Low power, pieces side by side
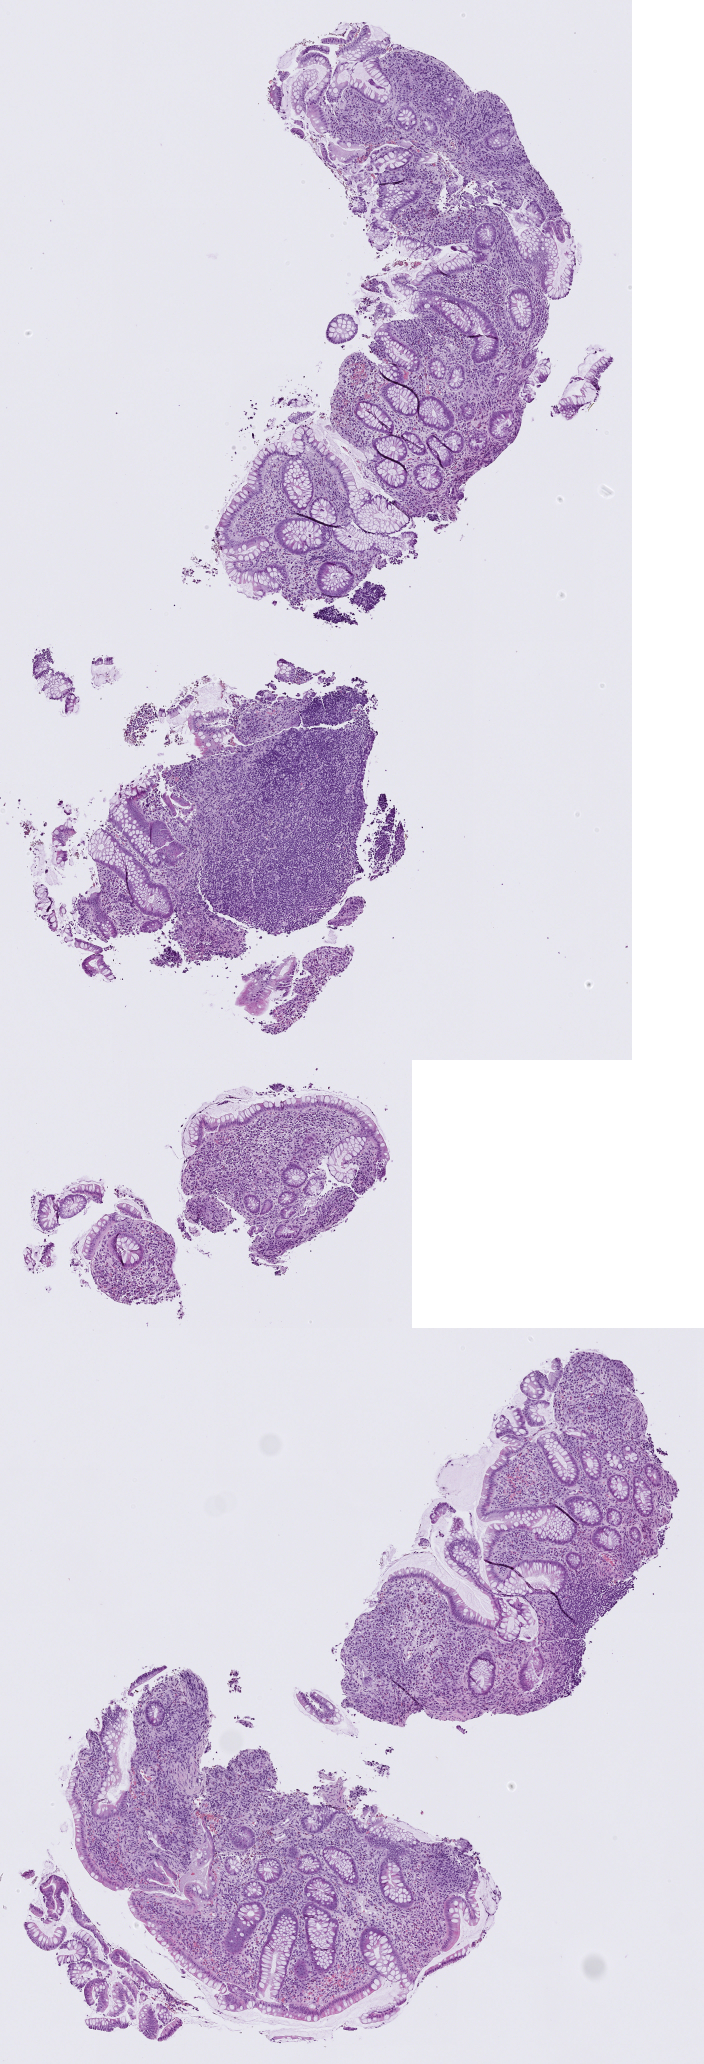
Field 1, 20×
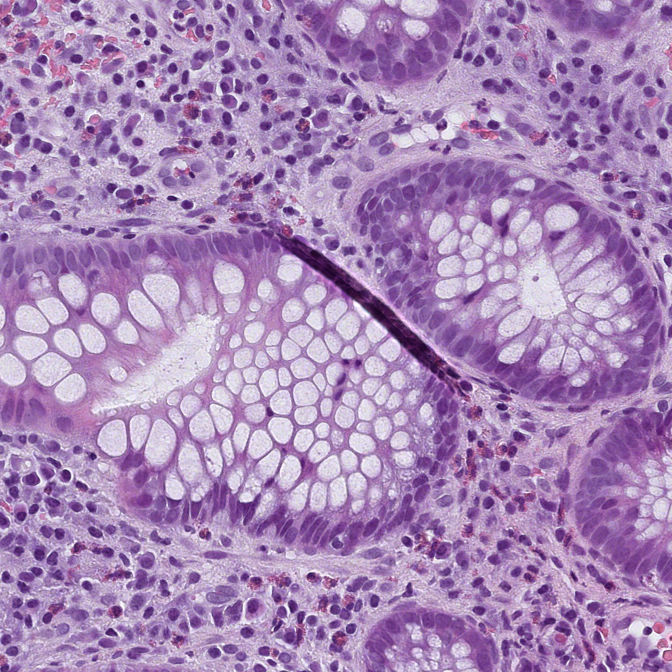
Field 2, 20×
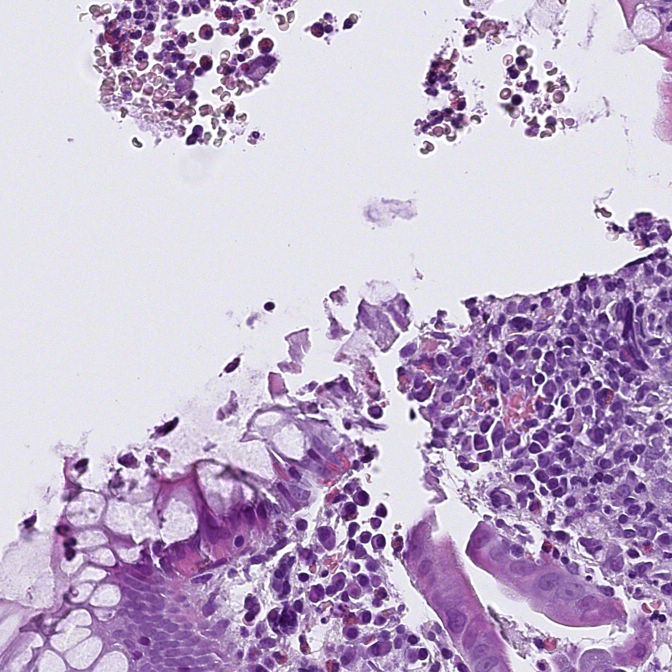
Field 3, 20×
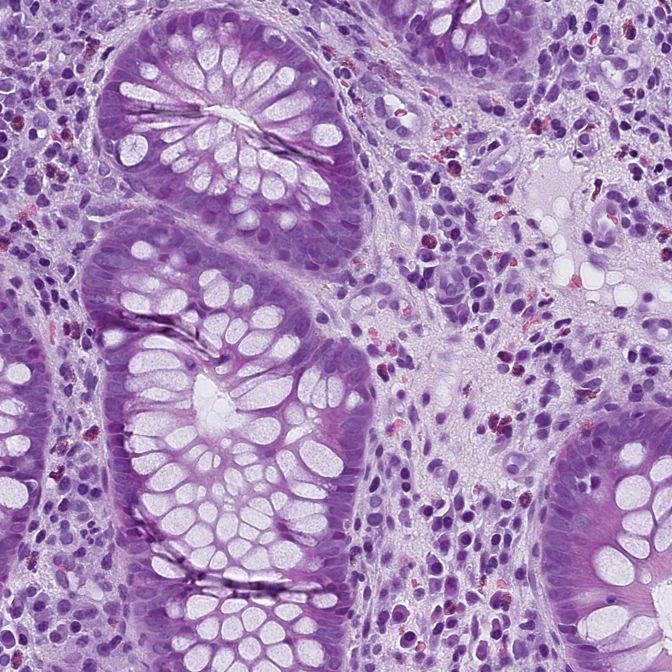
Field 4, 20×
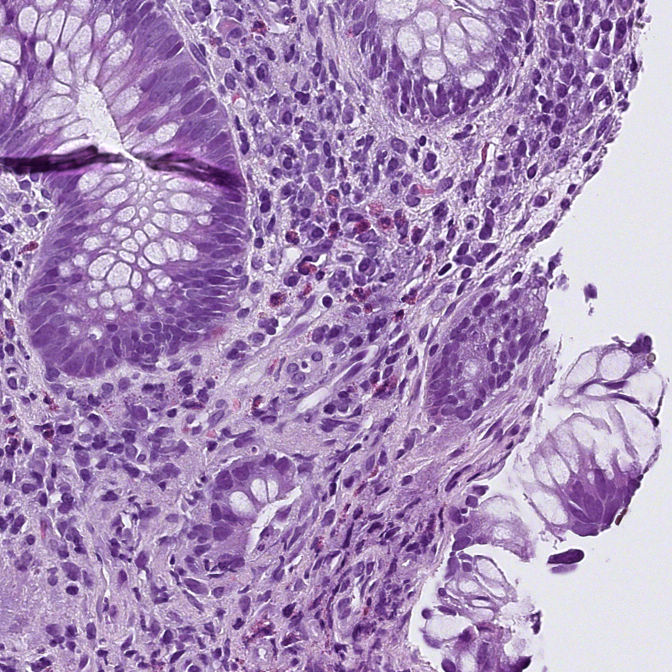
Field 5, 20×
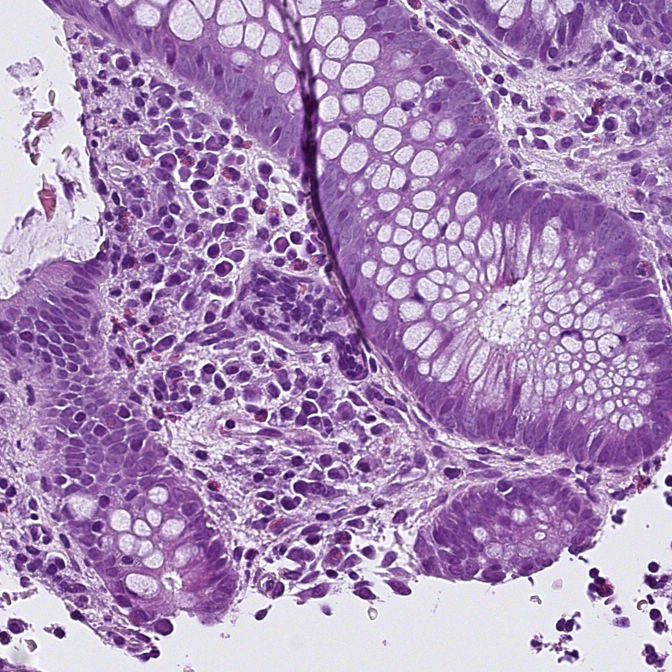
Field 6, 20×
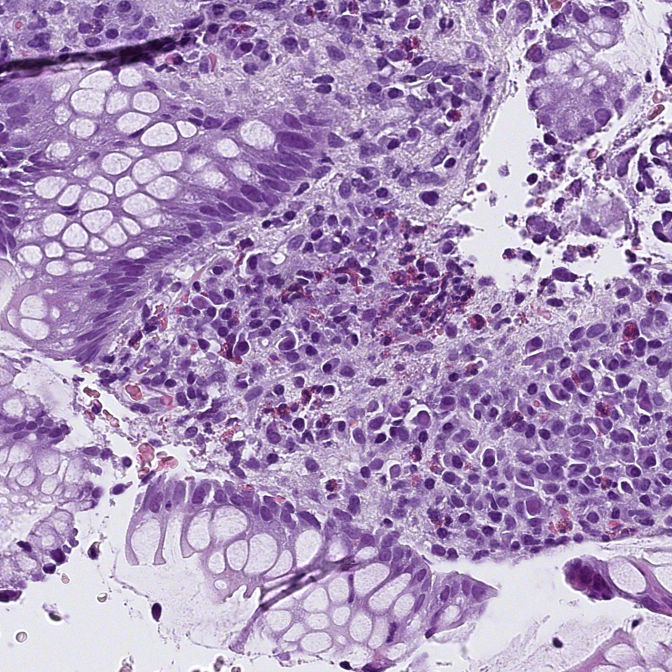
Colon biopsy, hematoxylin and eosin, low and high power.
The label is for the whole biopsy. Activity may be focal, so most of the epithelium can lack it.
Active colitis: neutrophils are present within the epithelium.